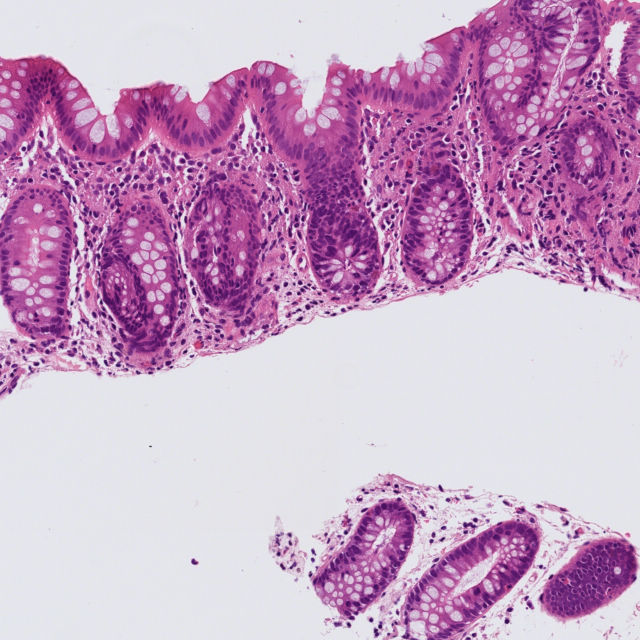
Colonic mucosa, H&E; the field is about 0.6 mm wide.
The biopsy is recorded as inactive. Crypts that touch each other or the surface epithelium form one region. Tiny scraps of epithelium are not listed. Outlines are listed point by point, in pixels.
Epithelium:
(639, 2) (502, 0) (466, 26) (430, 40) (419, 62) (376, 71) (338, 63) (329, 70) (311, 114) (303, 107) (297, 77) (275, 62) (258, 61) (241, 68) (239, 80) (216, 81) (199, 101) (174, 84) (128, 89) (115, 105) (110, 125) (82, 83) (47, 57) (0, 59) (0, 164) (48, 118) (70, 149) (92, 161) (112, 162) (151, 134) (184, 151) (209, 149) (229, 136) (247, 109) (256, 110) (278, 154) (301, 173) (314, 276) (335, 301) (353, 302) (373, 289) (384, 266) (378, 233) (363, 209) (363, 109) (420, 116) (442, 111) (470, 56) (481, 121) (500, 152) (513, 155) (562, 124) (558, 155) (563, 177) (572, 187) (593, 191) (609, 174) (616, 141) (609, 127) (592, 117) (569, 123) (569, 109) (611, 28) (622, 23) (627, 29) (617, 85) (628, 116) (639, 124)
(30, 183) (11, 201) (2, 219) (0, 293) (21, 333) (54, 340) (64, 336) (71, 321) (69, 296) (76, 226) (59, 190)
(245, 186) (211, 177) (181, 244) (152, 201) (131, 201) (112, 218) (98, 284) (136, 354) (158, 352) (179, 317) (182, 259) (210, 305) (236, 315) (247, 309) (261, 267) (264, 223)
(442, 158) (425, 161) (401, 238) (407, 275) (415, 285) (431, 290) (450, 284) (465, 269) (475, 236) (473, 201) (456, 169)
(399, 500) (386, 500) (371, 508) (347, 545) (329, 559) (313, 581) (319, 598) (346, 618) (375, 603) (396, 579) (410, 554) (416, 520)
(538, 532) (524, 522) (502, 522) (447, 553) (408, 591) (401, 608) (408, 638) (451, 639) (481, 618) (532, 567); excluding (498, 554) (498, 556) (490, 570) (477, 584) (460, 593) (455, 592) (455, 589) (462, 584) (463, 577) (469, 571) (471, 571) (481, 563) (490, 560) (495, 553)
(633, 548) (617, 538) (584, 546) (544, 587) (540, 601) (545, 610) (562, 620) (576, 619) (615, 600) (635, 580) (638, 562)
Epithelium makes up about 55% of the tissue, in 7 regions, 4 cut by the border.